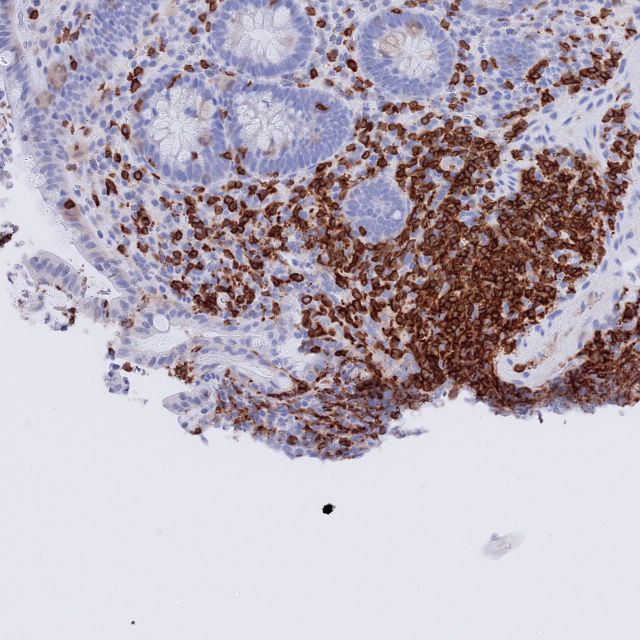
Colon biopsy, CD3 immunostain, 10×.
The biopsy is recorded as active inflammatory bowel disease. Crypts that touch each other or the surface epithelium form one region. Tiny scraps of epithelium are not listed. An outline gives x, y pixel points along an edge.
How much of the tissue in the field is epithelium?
About 30%.
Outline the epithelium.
0,0 0,78 21,154 38,181 41,201 69,235 69,243 111,286 94,292 83,269 48,250 22,257 30,277 63,294 92,322 116,325 115,354 136,367 168,371 185,364 196,374 222,371 270,401 305,393 327,364 326,356 304,363 283,354 277,328 267,317 228,324 171,299 143,303 139,279 100,242 71,190 71,138 92,123 126,45 169,0 96,0 79,29 82,41 51,64 43,87 36,83 19,37 18,0; excluding 187,337 185,341 165,351 157,351 153,348 148,348 145,345 147,341 156,338 159,334 167,334 172,327 183,330
129,121 131,146 171,182 205,185 233,169 272,178 330,157 350,134 349,110 329,93 235,78 216,95 203,80 173,71 137,95
211,27 221,59 252,77 277,77 298,68 314,45 312,24 293,0 228,0
382,11 360,32 359,61 363,72 398,97 429,97 439,92 455,67 455,47 445,30 423,13
455,1 463,9 468,12 474,13 480,17 494,19 495,18 508,18 520,12 526,11 538,4 542,0 455,0
490,48 492,58 498,65 512,73 527,71 541,59 540,47 531,36 506,36 497,40
385,180 359,186 348,201 347,216 366,237 391,237 404,226 407,203 401,192
212,392 209,388 183,390 165,397 161,404 169,412 181,414 204,406 210,401